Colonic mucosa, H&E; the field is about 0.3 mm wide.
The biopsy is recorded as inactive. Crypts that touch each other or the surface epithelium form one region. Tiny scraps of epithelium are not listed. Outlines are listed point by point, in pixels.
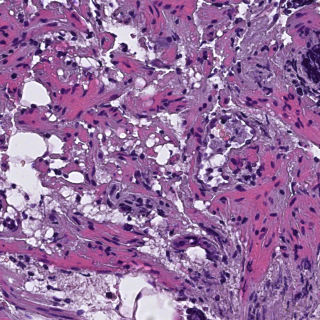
There is no epithelium in this field.